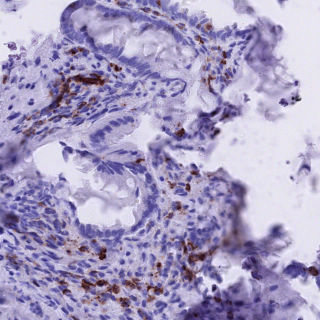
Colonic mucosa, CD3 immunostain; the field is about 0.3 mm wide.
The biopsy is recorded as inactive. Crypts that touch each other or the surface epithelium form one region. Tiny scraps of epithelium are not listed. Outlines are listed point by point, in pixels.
Epithelium:
77,0 60,16 63,35 161,87 150,100 108,118 77,141 57,143 64,161 71,156 77,170 91,172 95,183 102,182 95,190 86,179 63,200 72,226 86,239 118,240 142,227 158,207 159,187 140,150 127,140 141,117 151,116 174,141 204,137 221,110 225,86 196,68 203,60 201,52 174,26 135,10; excluding 77,209 88,200 95,198 100,201 101,209 104,212 109,210 120,212 125,207 130,207 134,221 129,225 123,224 118,218 113,224 109,225 87,223 80,220
128,0 143,6 156,8 175,19 186,23 191,28 212,41 224,43 234,39 250,40 252,42 250,51 257,62 252,69 261,79 268,79 277,66 277,60 272,53 272,47 263,36 264,29 269,25 263,18 257,17 253,23 243,28 240,28 237,23 223,27 216,27 205,11 190,11 184,1
248,241 245,248 251,272 265,284 266,291 275,291 285,300 280,308 283,311 291,310 295,313 305,307 315,319 319,319 319,310 292,287 292,281 295,279 303,285 308,285 313,281 319,291 319,265 308,266 292,262 282,266 278,257 286,249 286,246 278,244 274,234 259,241
Epithelium makes up about 30% of the tissue, in 3 regions, 3 cut by the border.